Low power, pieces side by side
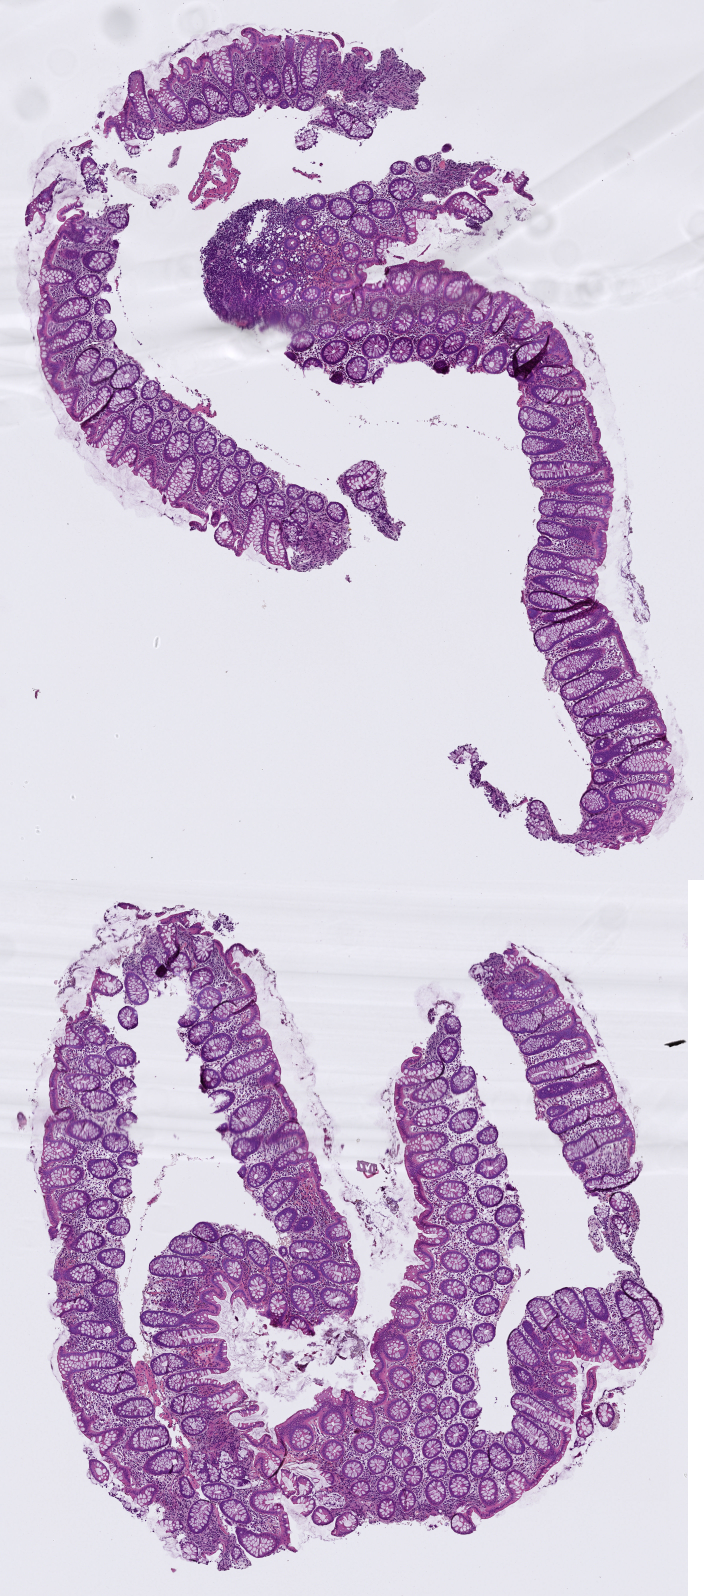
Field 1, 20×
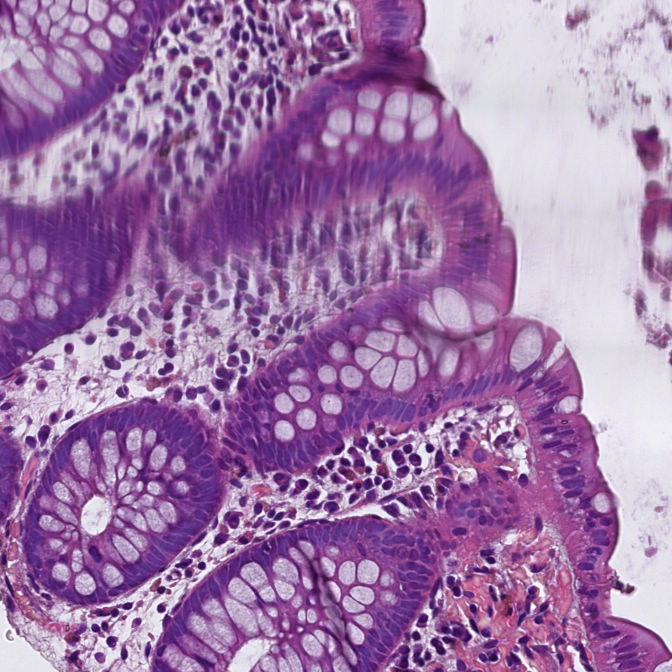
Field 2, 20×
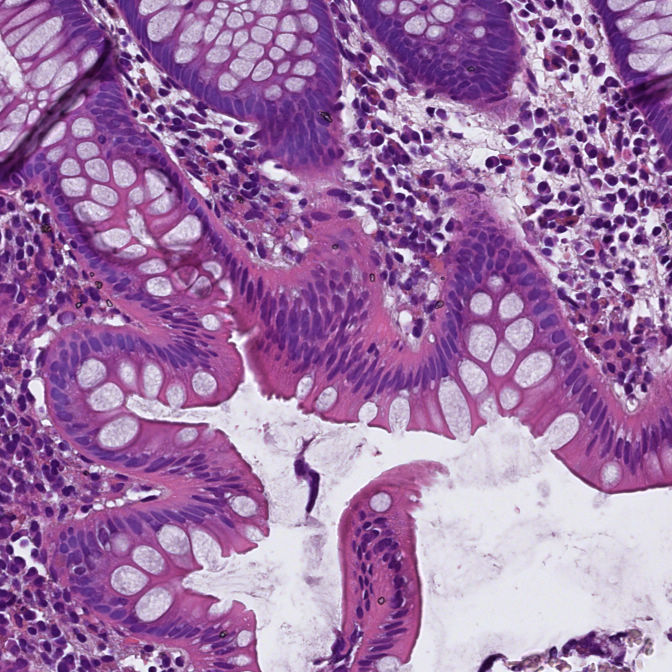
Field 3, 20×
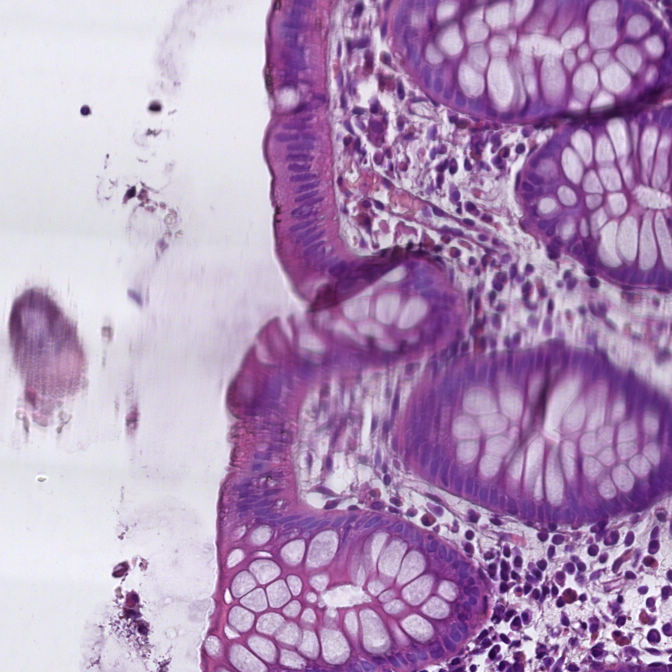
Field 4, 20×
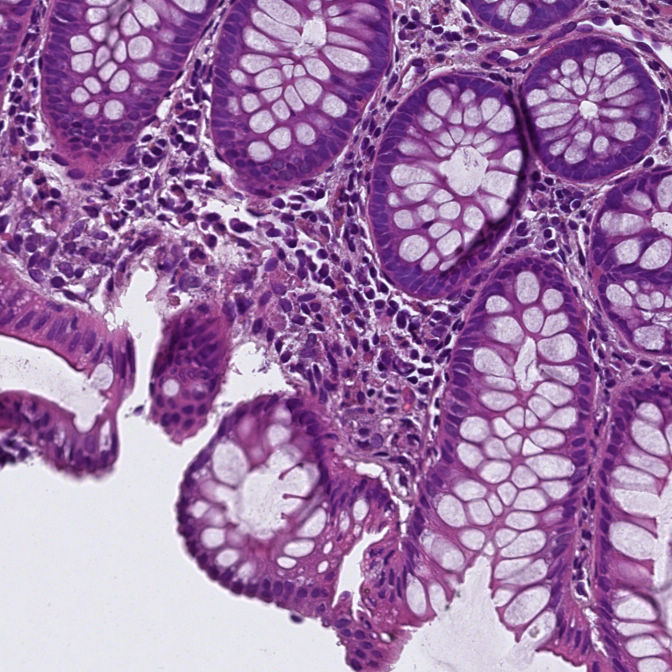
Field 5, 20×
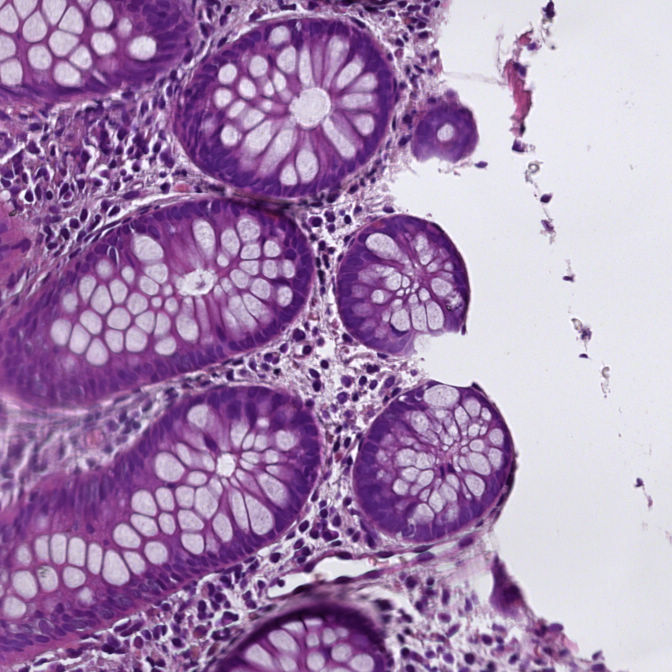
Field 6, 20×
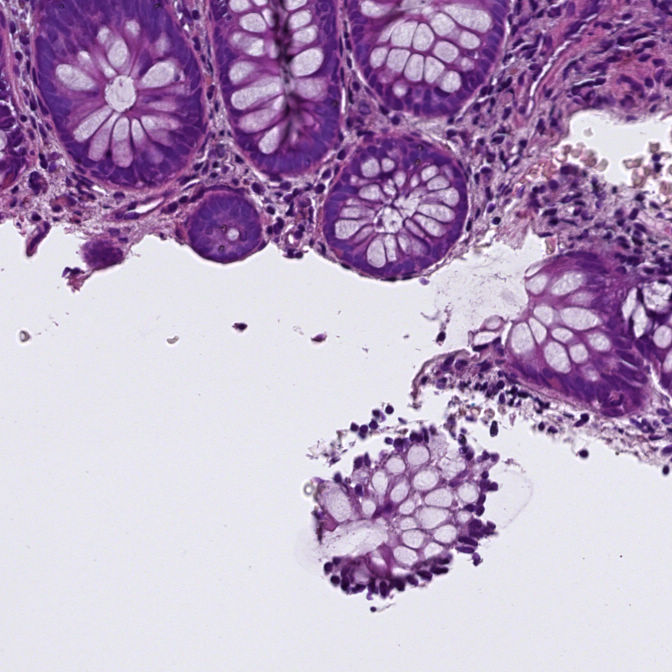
Colon biopsy, hematoxylin and eosin, low and high power.
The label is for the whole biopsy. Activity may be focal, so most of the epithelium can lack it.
Inactive: the epithelium is free of neutrophils.